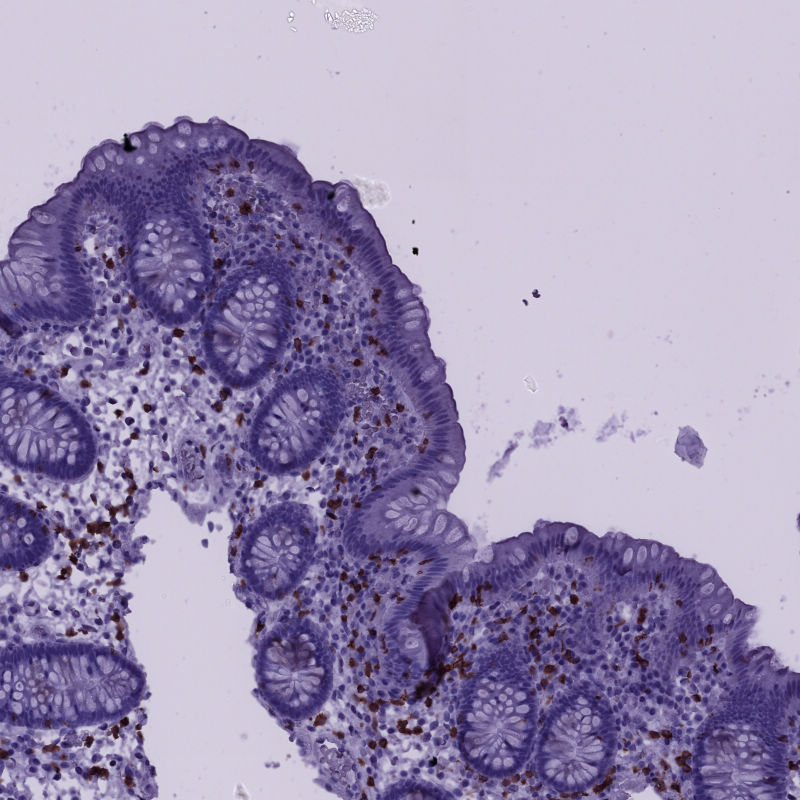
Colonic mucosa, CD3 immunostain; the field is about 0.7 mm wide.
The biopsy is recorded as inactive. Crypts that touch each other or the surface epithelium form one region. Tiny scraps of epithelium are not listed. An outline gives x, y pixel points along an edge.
Epithelium makes up about 50% of the tissue, in 10 regions, 4 cut by the border.
Epithelium:
(17, 229) (0, 261) (2, 460) (28, 473) (81, 485) (96, 462) (96, 438) (78, 410) (57, 392) (18, 378) (1, 349) (3, 337) (22, 324) (82, 324) (93, 315) (94, 285) (81, 263) (81, 221) (104, 214) (116, 220) (134, 293) (160, 323) (182, 326) (195, 318) (213, 284) (211, 244) (203, 237) (200, 217) (208, 177) (218, 170) (249, 172) (284, 193) (311, 231) (333, 239) (363, 276) (375, 307) (375, 355) (407, 394) (423, 426) (418, 455) (359, 498) (342, 526) (342, 542) (353, 558) (407, 556) (417, 566) (412, 584) (382, 622) (386, 679) (397, 689) (409, 689) (431, 674) (456, 606) (504, 598) (545, 566) (570, 564) (589, 579) (583, 622) (593, 645) (602, 642) (618, 607) (652, 591) (667, 597) (671, 614) (652, 641) (654, 670) (665, 683) (701, 650) (724, 644) (729, 683) (695, 738) (694, 798) (786, 798) (792, 779) (788, 732) (792, 714) (799, 711) (799, 672) (786, 668) (766, 645) (751, 645) (758, 614) (714, 568) (657, 541) (613, 532) (598, 535) (559, 521) (538, 524) (481, 551) (467, 525) (448, 509) (467, 445) (446, 366) (431, 346) (430, 317) (418, 287) (393, 262) (355, 188) (344, 181) (334, 186) (314, 181) (288, 148) (250, 138) (225, 122) (180, 117) (172, 125) (153, 123) (91, 150) (79, 176) (36, 207)
(280, 251) (262, 255) (230, 275) (203, 323) (209, 366) (235, 389) (252, 388) (267, 377) (292, 337) (294, 271)
(350, 377) (320, 365) (277, 383) (259, 405) (247, 435) (249, 454) (272, 477) (310, 469) (334, 443) (346, 418)
(0, 495) (0, 577) (6, 573) (22, 574) (49, 556) (53, 548) (52, 535) (41, 516) (28, 505)
(298, 502) (269, 509) (243, 542) (239, 571) (252, 590) (268, 600) (289, 595) (312, 562) (315, 520) (311, 510)
(293, 618) (277, 625) (262, 640) (255, 658) (261, 696) (273, 710) (286, 718) (304, 720) (318, 713) (329, 697) (334, 652) (316, 624)
(497, 639) (480, 651) (461, 688) (457, 743) (476, 772) (509, 780) (523, 768) (534, 743) (535, 674) (517, 641)
(146, 679) (132, 661) (104, 645) (0, 646) (0, 722) (58, 730) (114, 721) (139, 705)
(586, 685) (567, 691) (550, 708) (538, 741) (537, 775) (563, 795) (597, 788) (610, 774) (618, 748) (610, 703)
(382, 799) (454, 799) (447, 791) (430, 782) (413, 779) (392, 785)